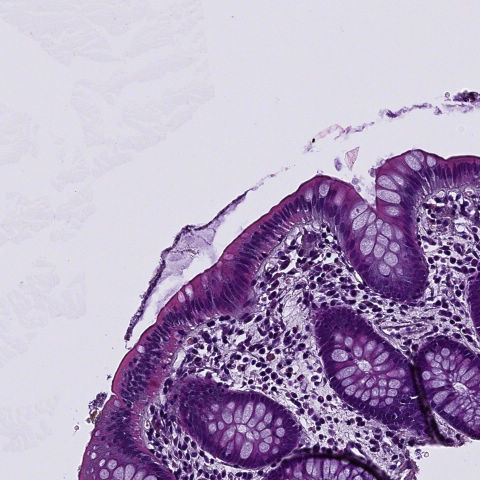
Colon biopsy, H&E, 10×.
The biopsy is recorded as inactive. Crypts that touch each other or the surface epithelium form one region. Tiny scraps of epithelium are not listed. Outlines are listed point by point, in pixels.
Epithelium:
479,157 445,158 420,149 394,156 375,171 372,202 346,182 320,175 249,226 217,263 169,300 124,358 78,479 175,479 147,449 147,408 186,338 208,318 240,310 260,269 299,228 330,225 373,290 405,304 420,299 429,271 417,244 417,207 443,191 479,190
171,396 182,426 215,457 250,470 280,460 266,479 388,479 350,450 308,451 288,459 300,441 300,425 289,410 261,393 228,390 195,377
317,316 315,338 326,376 343,402 383,425 433,440 430,407 452,427 479,440 479,355 462,343 437,337 411,363 353,311 335,307
479,272 474,278 468,291 469,308 472,315 472,321 479,339
Epithelium makes up about 50% of the tissue, in 4 regions, 4 cut by the border.